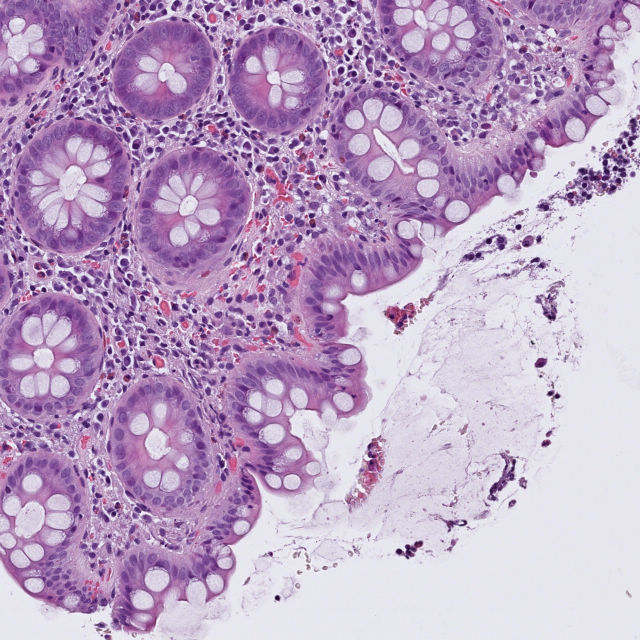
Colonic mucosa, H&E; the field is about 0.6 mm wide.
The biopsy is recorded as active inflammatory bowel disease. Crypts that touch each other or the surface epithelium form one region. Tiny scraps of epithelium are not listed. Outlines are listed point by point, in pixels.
Epithelium:
0,109 36,87 57,63 85,61 101,41 117,0 4,0; excluding 35,27 36,29 34,32 34,36 27,43 27,54 16,61 10,54 10,39 17,35 25,36 31,27
65,121 39,135 24,152 15,173 14,199 20,221 35,241 75,254 108,235 131,178 126,153 113,132 90,122; excluding 78,167 86,179 77,192 76,196 72,199 67,199 61,196 46,207 42,208 41,202 46,197 61,191 62,175 70,167
639,0 505,0 535,22 579,33 582,51 571,92 491,149 461,152 425,113 393,92 364,88 347,97 330,130 332,153 348,180 386,207 391,237 376,245 331,235 312,246 299,293 306,331 301,352 251,355 223,392 223,406 249,445 228,481 214,475 201,412 184,388 161,376 123,398 109,438 115,472 162,518 194,519 198,543 186,554 143,546 124,559 114,580 115,629 150,631 166,600 174,595 188,602 194,584 203,587 207,602 225,592 237,563 232,546 262,512 260,487 291,497 317,477 309,471 314,457 291,432 290,419 327,410 347,419 366,404 365,359 346,341 343,301 405,279 423,261 425,227 446,235 504,195 503,180 517,189 526,175 541,170 548,147 584,140 605,115 591,101 608,103 616,47 632,29 627,10 639,11; excluding 153,429 159,430 166,437 165,446 169,449 167,453 159,458 153,457 146,447 147,437
189,23 160,21 151,25 117,59 114,90 128,109 143,118 159,122 182,113 201,98 211,83 215,68 212,48
273,27 254,35 237,53 229,72 229,95 248,122 263,131 284,134 299,129 317,112 326,92 327,72 323,57 309,39 291,29
379,0 385,39 416,74 472,90 489,81 504,44 479,0
203,147 176,151 157,164 136,214 140,245 166,278 181,282 223,259 252,203 242,173
62,295 36,299 0,338 0,390 11,408 29,418 75,408 94,388 104,359 96,322
0,468 0,560 29,596 91,614 107,605 100,583 77,561 89,509 85,484 71,465 37,453; excluding 37,503 44,511 44,520 40,529 27,537 18,535 16,533 17,517 20,510 28,503
Epithelium makes up about 50% of the tissue, in 9 regions, 5 cut by the border.